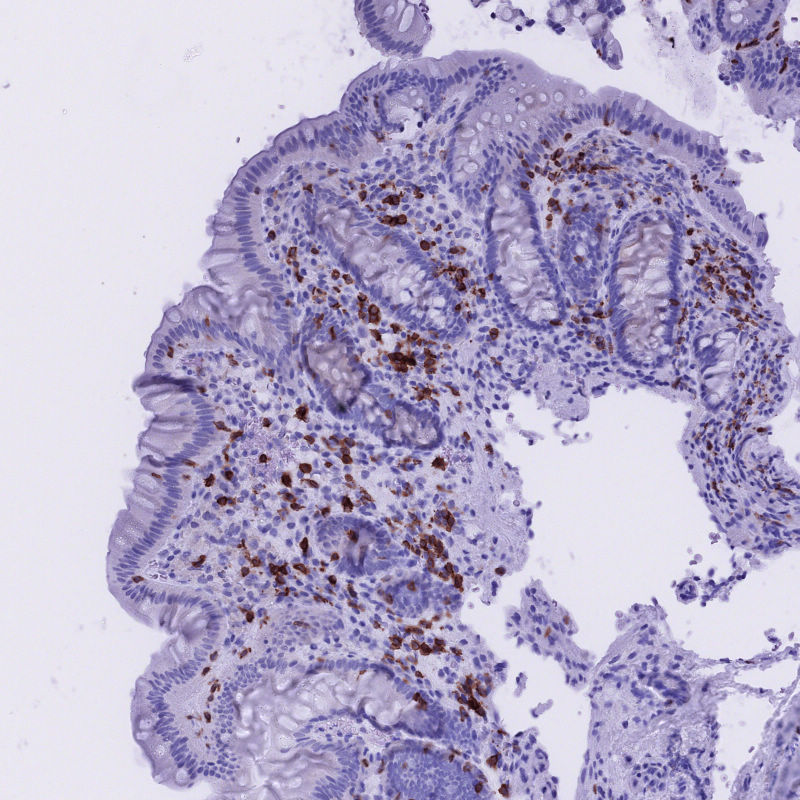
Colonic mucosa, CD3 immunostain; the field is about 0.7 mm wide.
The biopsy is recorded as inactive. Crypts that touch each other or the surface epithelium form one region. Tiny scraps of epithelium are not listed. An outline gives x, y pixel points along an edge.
Epithelium makes up about 40% of the tissue, in 12 regions, 5 cut by the border.
Epithelium:
718,137 631,93 591,93 507,51 422,58 428,31 414,5 354,0 364,35 402,61 367,69 337,110 273,139 238,172 210,227 212,245 203,263 212,284 194,288 167,310 135,385 152,416 139,439 133,489 109,541 107,578 130,613 171,637 137,682 132,703 134,737 159,781 174,788 207,782 214,788 208,799 342,799 360,776 360,751 311,733 344,715 383,731 479,745 471,719 444,709 381,664 303,662 299,654 307,644 337,636 345,625 330,612 298,604 282,606 267,620 251,650 213,682 205,727 193,722 192,704 214,658 222,618 204,596 159,584 144,571 189,502 196,466 227,428 223,407 174,371 180,354 237,348 278,367 294,350 290,295 261,243 263,187 299,158 352,163 407,143 451,96 465,91 447,128 443,173 459,204 484,218 487,268 505,306 527,327 548,330 565,318 531,191 542,160 580,132 615,128 680,158 696,176 693,192 701,206 762,250 766,226 747,210
489,15 493,20 497,19 502,23 513,25 516,34 524,28 531,28 537,23 530,16 532,12 531,7 532,10 526,13 520,7 514,6 510,0 499,0 495,10
548,2 547,21 554,31 576,29 591,40 599,57 613,68 620,67 622,53 619,40 612,32 612,25 625,9 621,0
680,0 687,40 705,57 720,52 720,79 745,91 756,111 770,99 799,99 797,55 761,40 778,0 716,0 714,6 711,0
305,193 300,213 312,234 386,312 444,341 465,334 460,302 406,236 373,222 331,188 317,185
598,204 585,203 572,208 559,234 562,269 578,289 592,288 599,274 607,215
660,211 638,214 624,226 608,279 608,315 617,350 636,367 660,367 674,355 683,231 676,219
304,327 303,363 315,388 336,416 390,445 424,450 442,443 439,418 398,399 356,355 353,340 332,316 324,314
714,320 700,330 693,352 699,368 702,401 710,410 724,410 736,394 734,362 740,333 731,323
318,528 316,541 320,550 341,571 372,574 388,570 396,563 397,550 391,540 368,521 337,516
446,587 414,575 391,585 383,597 394,612 418,617 440,606 449,598
379,764 384,799 492,798 479,769 414,742 392,749